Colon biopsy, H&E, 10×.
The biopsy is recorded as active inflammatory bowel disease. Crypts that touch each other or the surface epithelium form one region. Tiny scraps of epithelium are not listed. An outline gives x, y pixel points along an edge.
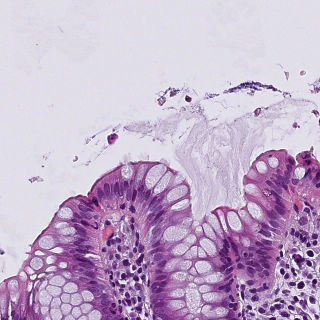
Epithelium:
(319, 161) (310, 151) (262, 153) (244, 177) (244, 204) (197, 220) (177, 171) (130, 160) (60, 206) (0, 284) (0, 319) (125, 319) (99, 260) (101, 225) (118, 213) (138, 221) (148, 243) (156, 319) (241, 319) (238, 279) (272, 284) (293, 203) (319, 201)
Epithelium makes up about 60% of the tissue, in 1 region, 1 cut by the border.